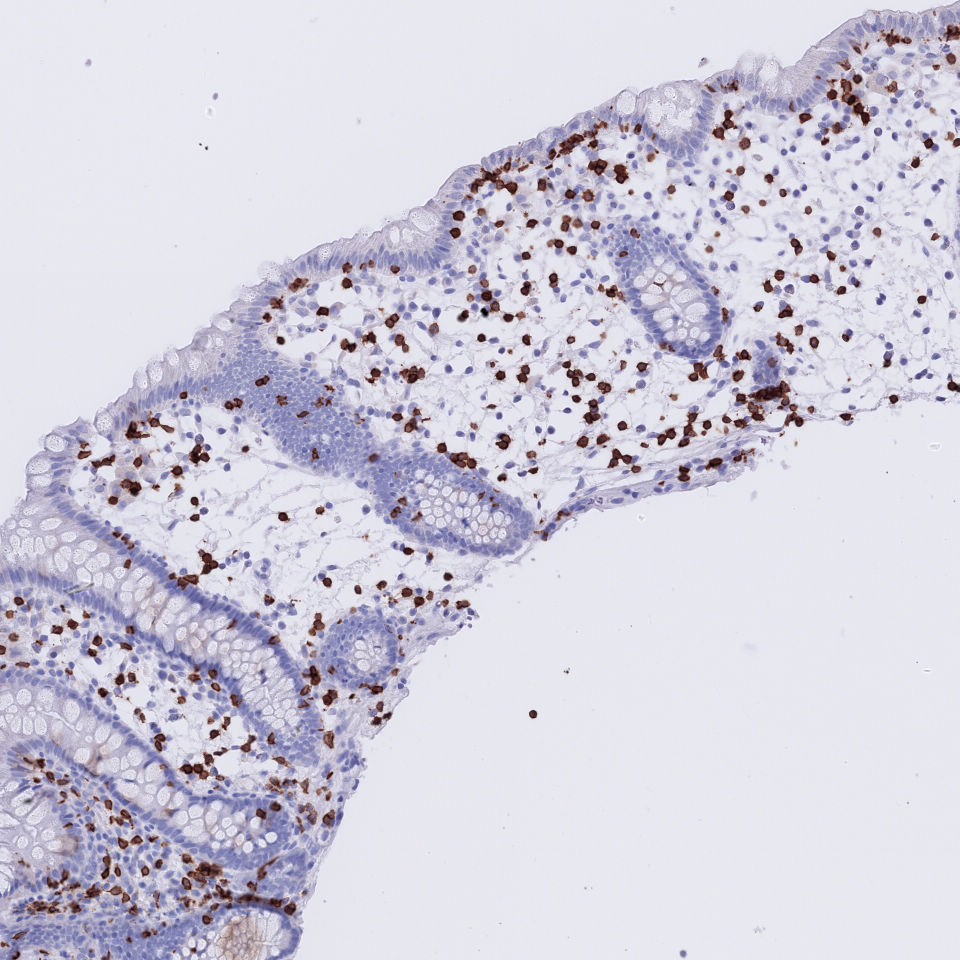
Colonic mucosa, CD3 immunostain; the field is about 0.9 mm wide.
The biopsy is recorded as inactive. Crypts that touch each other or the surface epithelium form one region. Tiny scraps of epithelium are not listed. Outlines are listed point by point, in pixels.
Epithelium:
959,0 915,13 869,9 842,23 793,65 783,67 763,54 742,56 733,67 703,80 666,81 640,92 625,88 564,124 459,167 435,196 371,234 358,232 319,244 281,265 275,278 247,286 189,344 150,363 144,378 134,378 131,387 97,411 92,421 79,416 44,437 42,449 25,466 26,495 0,526 0,595 52,593 65,611 75,608 108,618 164,658 221,685 234,713 277,758 299,768 317,765 327,735 324,716 280,636 236,604 179,576 123,528 75,500 70,479 95,444 91,438 116,442 176,403 218,405 255,420 276,449 307,473 345,478 367,492 377,516 409,542 488,559 514,555 536,532 534,514 481,474 444,455 382,442 326,380 270,344 274,313 283,297 340,273 400,277 434,272 459,250 471,192 485,175 533,165 577,136 632,135 675,162 696,162 707,150 726,98 743,97 749,108 769,116 804,113 875,43 911,46 959,39; excluding 649,105 654,99 658,99 661,104 667,102 674,104 677,112 693,108 694,111 691,116 692,125 687,129 672,126 666,116 663,116 657,123 653,122
620,223 610,252 624,304 661,351 707,359 725,333 719,288 670,235 638,219
756,338 752,341 752,378 759,386 769,385 781,378 782,360 772,346 763,339
367,610 348,614 335,623 319,653 324,677 348,691 374,690 393,675 400,657 400,640 392,625
0,664 0,814 17,821 0,826 0,959 296,954 302,930 272,897 313,865 283,852 283,804 200,794 88,693; excluding 2,917 16,902 64,886 84,871 88,860 77,811 36,773 44,759 100,783 120,806 181,850 223,869 255,872 257,890 267,895 243,895 160,928 125,919 101,925 87,917
Epithelium makes up about 45% of the tissue, in 5 regions, 2 cut by the border.